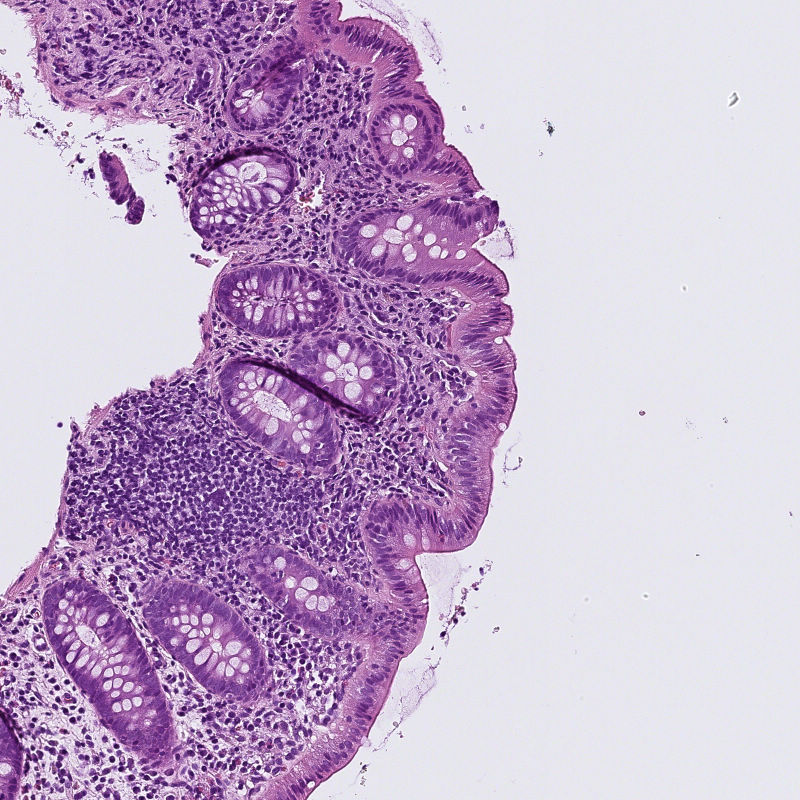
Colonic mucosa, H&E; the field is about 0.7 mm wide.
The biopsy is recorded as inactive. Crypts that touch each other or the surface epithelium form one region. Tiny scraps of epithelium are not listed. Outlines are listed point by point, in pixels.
Epithelium:
(340, 0) (292, 0) (298, 3) (298, 26) (258, 55) (234, 84) (228, 117) (234, 128) (249, 135) (273, 129) (287, 115) (304, 60) (316, 46) (333, 47) (375, 70) (368, 127) (378, 161) (393, 177) (436, 184) (443, 193) (414, 206) (384, 206) (357, 217) (336, 235) (340, 256) (383, 281) (464, 295) (472, 308) (458, 322) (453, 344) (476, 373) (478, 390) (444, 438) (442, 462) (452, 478) (452, 506) (387, 500) (374, 505) (364, 521) (365, 540) (390, 604) (360, 601) (355, 590) (287, 549) (264, 546) (252, 557) (249, 573) (259, 590) (297, 625) (368, 647) (368, 658) (344, 702) (334, 703) (323, 720) (326, 731) (258, 799) (308, 799) (363, 745) (400, 662) (418, 645) (426, 627) (428, 591) (416, 557) (454, 553) (477, 538) (494, 488) (494, 449) (518, 395) (515, 357) (506, 339) (514, 323) (504, 301) (509, 284) (475, 246) (494, 230) (499, 206) (475, 196) (480, 186) (472, 167) (445, 141) (442, 110) (418, 79) (422, 67) (414, 46) (382, 21) (341, 19)
(102, 153) (99, 157) (99, 164) (111, 199) (120, 205) (125, 205) (127, 217) (132, 223) (140, 223) (145, 211) (145, 202) (129, 181) (120, 158) (115, 154)
(289, 155) (269, 145) (251, 145) (209, 162) (198, 176) (191, 201) (190, 222) (195, 231) (210, 240) (221, 238) (250, 217) (280, 207) (299, 181)
(216, 292) (228, 319) (268, 340) (313, 331) (341, 307) (336, 288) (324, 276) (281, 263) (234, 271) (221, 280)
(396, 369) (371, 342) (341, 333) (308, 342) (285, 364) (236, 358) (224, 367) (219, 385) (241, 431) (284, 460) (323, 471) (339, 454) (329, 406) (364, 423) (375, 421) (392, 404)
(56, 584) (43, 598) (42, 619) (59, 662) (128, 749) (154, 768) (166, 765) (178, 735) (130, 620) (85, 580)
(153, 583) (143, 615) (168, 653) (214, 694) (256, 699) (270, 672) (259, 642) (238, 615) (197, 584)
(0, 706) (0, 799) (16, 799) (23, 776) (24, 749) (9, 716)
Epithelium makes up about 40% of the tissue, in 8 regions, 2 cut by the border.